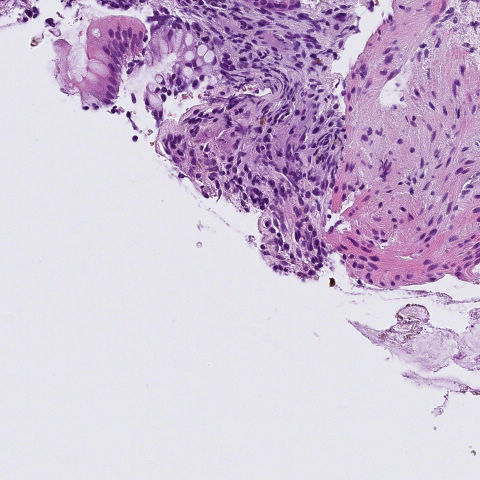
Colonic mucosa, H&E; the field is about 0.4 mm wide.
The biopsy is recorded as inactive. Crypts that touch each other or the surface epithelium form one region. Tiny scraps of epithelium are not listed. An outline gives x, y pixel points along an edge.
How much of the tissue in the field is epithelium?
About 10%.
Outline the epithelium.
223,57 196,22 164,15 143,21 109,16 94,21 86,30 85,67 78,75 74,46 64,38 55,41 53,76 63,94 77,95 83,106 95,110 111,105 118,96 129,62 154,66 174,56 167,80 173,87 197,86 197,77 219,68
241,0 264,12 274,13 294,11 300,8 303,3 302,0